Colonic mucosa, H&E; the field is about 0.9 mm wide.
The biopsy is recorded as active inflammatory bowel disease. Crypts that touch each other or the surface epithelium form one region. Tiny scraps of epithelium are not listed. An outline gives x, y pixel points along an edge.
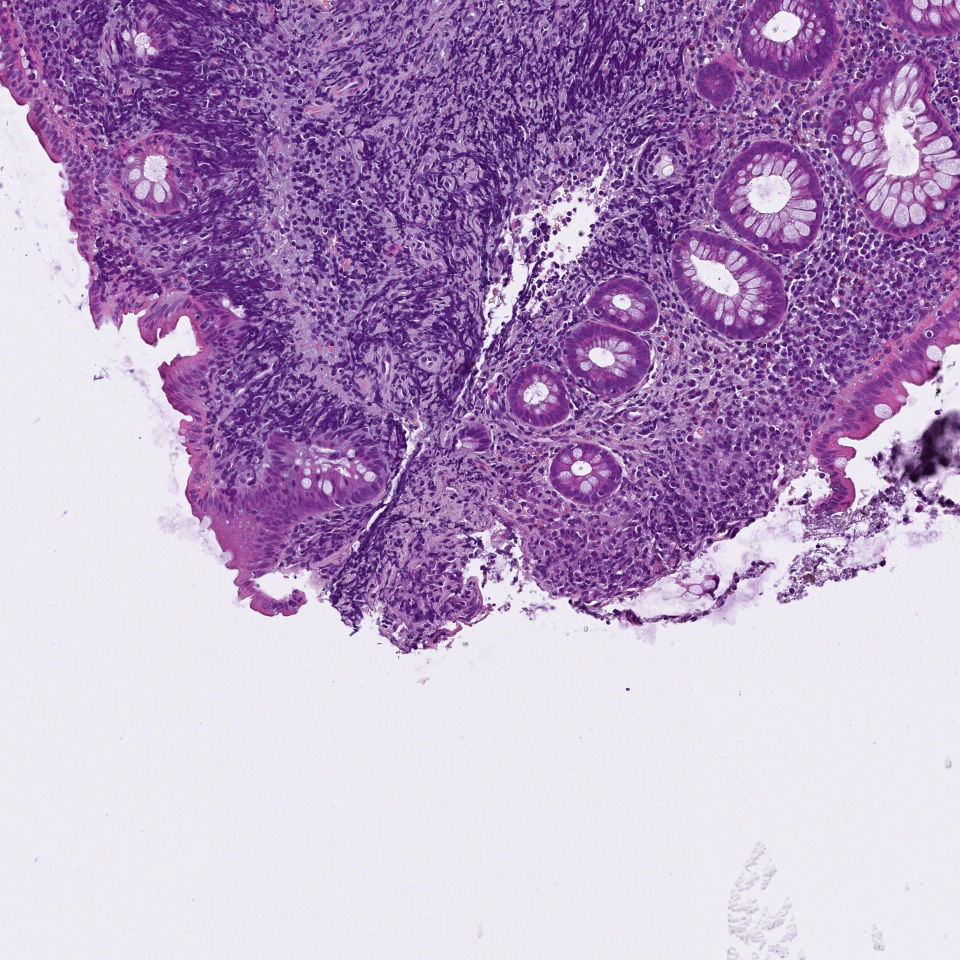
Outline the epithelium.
0,0 0,82 17,104 28,106 26,120 49,158 62,165 70,228 77,236 76,248 88,265 92,317 97,324 120,323 124,315 132,313 137,316 143,340 152,345 173,332 181,317 188,318 197,352 178,355 160,369 166,397 184,417 177,433 191,468 185,489 193,515 207,524 222,553 229,557 227,568 237,571 239,598 248,598 253,610 268,617 293,615 305,602 301,592 274,598 256,580 274,569 289,530 302,518 375,498 388,477 382,454 368,434 336,428 302,440 276,432 268,444 267,465 253,484 219,486 208,479 211,457 204,436 203,397 243,325 222,291 163,296 131,291 110,303 99,299 101,280 92,248 102,204 93,188 95,166 52,107 44,84 27,66 6,13 6,2
156,6 147,3 135,9 103,33 97,47 102,64 127,62 143,67 168,50 172,41 167,19
728,60 711,62 700,70 696,78 696,86 701,95 717,104 729,100 735,91 736,74
740,27 739,48 746,62 794,81 824,70 840,40 828,0 757,0; excluding 781,11 795,15 799,18 801,24 797,33 791,39 775,41 768,38 763,33 763,30 767,23
913,55 889,60 843,97 828,129 862,210 896,236 934,226 959,197 959,140 932,101 932,70; excluding 907,106 914,115 907,118 908,121 904,127 912,132 915,141 914,146 918,151 919,160 918,170 911,176 894,176 886,173 890,160 887,157 888,148 883,128 888,121 889,109 895,113
886,0 893,13 920,34 942,37 959,30 959,0
151,134 111,156 109,178 133,204 165,214 190,203 199,173 178,139; excluding 148,157 159,156 165,160 166,165 164,168 164,177 162,179 153,181 145,176 145,162
683,234 672,252 672,276 702,321 736,340 763,337 781,322 787,297 772,264 730,238 701,230; excluding 691,257 696,256 703,261 722,264 737,282 738,293 734,296 719,293 698,278 697,270
757,142 722,178 714,205 725,223 752,244 774,254 798,252 816,238 826,208 816,171 804,153 787,143; excluding 783,177 788,182 791,193 785,206 773,213 757,211 748,199 751,181 761,176
534,365 524,369 511,383 508,402 519,420 544,428 562,421 571,405 565,385 556,372 544,365
628,278 612,280 592,295 588,307 601,322 577,329 565,344 565,360 574,375 607,398 633,389 651,362 650,348 635,333 655,322 658,308 649,289
959,287 930,325 923,327 879,370 846,392 812,444 829,492 817,502 815,512 819,517 848,509 856,497 845,470 856,450 840,444 839,439 867,438 906,404 909,393 903,383 921,386 932,380 942,367 946,348 959,344
479,423 468,424 459,430 449,443 449,449 458,464 471,467 489,456 492,447 490,434
577,442 564,447 556,455 549,479 564,496 592,506 610,496 619,483 622,470 608,451 596,444
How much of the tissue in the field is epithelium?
About 20%.